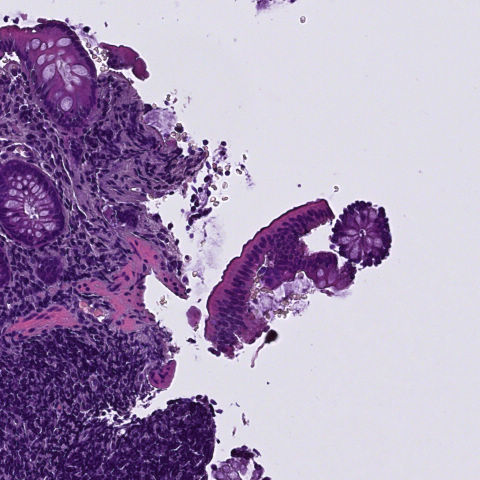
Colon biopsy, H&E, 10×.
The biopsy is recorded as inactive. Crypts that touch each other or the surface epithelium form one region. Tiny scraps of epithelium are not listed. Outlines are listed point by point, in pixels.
Epithelium:
1,28 0,61 16,59 34,98 57,126 68,132 83,128 103,103 105,94 100,89 95,65 76,33 57,20 41,20 33,27
103,45 108,67 117,70 131,70 135,76 142,80 148,77 145,63 137,52 126,46
13,160 0,170 0,223 15,241 33,249 45,248 66,228 62,199 44,172
384,213 358,201 336,216 319,200 276,219 244,247 214,289 206,338 226,356 256,338 264,324 252,307 257,278 270,290 304,278 321,289 347,288 359,266 379,263 389,252 392,237; excluding 329,224 331,226 331,234 328,237 330,242 329,249 327,251 311,251 304,241 304,238 318,227
58,257 47,257 41,259 34,271 37,279 48,287 52,287 57,284 63,273 64,265
174,360 169,360 165,363 160,361 148,372 148,381 154,388 162,391 170,386 174,378 177,365
Epithelium makes up about 25% of the tissue, in 6 regions, 2 cut by the border.